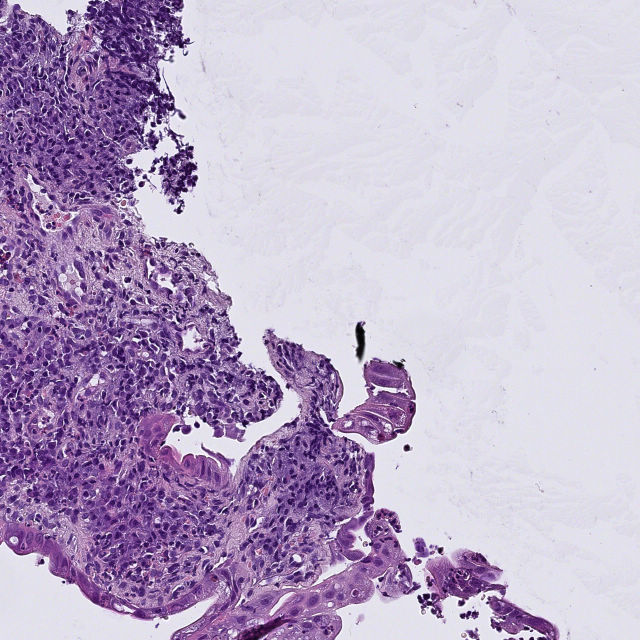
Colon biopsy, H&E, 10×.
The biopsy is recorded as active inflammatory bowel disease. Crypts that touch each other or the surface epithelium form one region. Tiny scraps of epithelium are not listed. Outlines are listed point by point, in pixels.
Epithelium makes up about 20% of the tissue, in 5 regions, 2 cut by the border.
Epithelium:
402,360 375,358 363,368 366,400 340,417 331,429 357,434 377,444 406,433 417,411 417,395
420,589 408,565 411,559 397,538 402,532 397,514 374,508 376,460 371,453 366,453 362,462 362,514 343,524 328,544 335,564 347,561 347,568 310,589 268,590 250,601 240,601 245,567 228,557 176,600 136,605 92,583 61,546 40,530 0,518 0,546 4,543 20,556 45,556 53,574 76,585 99,607 140,620 164,620 216,598 199,619 178,629 170,639 335,639 343,627 339,609 364,603 376,591 391,600
139,425 136,434 139,445 166,466 193,480 224,491 230,488 232,483 230,467 233,459 204,448 209,454 208,457 193,454 183,455 166,443 174,421 170,414 156,412 148,416
425,565 435,578 435,589 442,600 450,595 464,599 481,590 504,588 495,583 503,570 490,565 480,553 466,548 454,551 449,557 431,557
488,598 490,607 502,616 500,625 506,632 517,634 527,627 548,639 559,639 559,630 542,617 529,613 507,599 495,596